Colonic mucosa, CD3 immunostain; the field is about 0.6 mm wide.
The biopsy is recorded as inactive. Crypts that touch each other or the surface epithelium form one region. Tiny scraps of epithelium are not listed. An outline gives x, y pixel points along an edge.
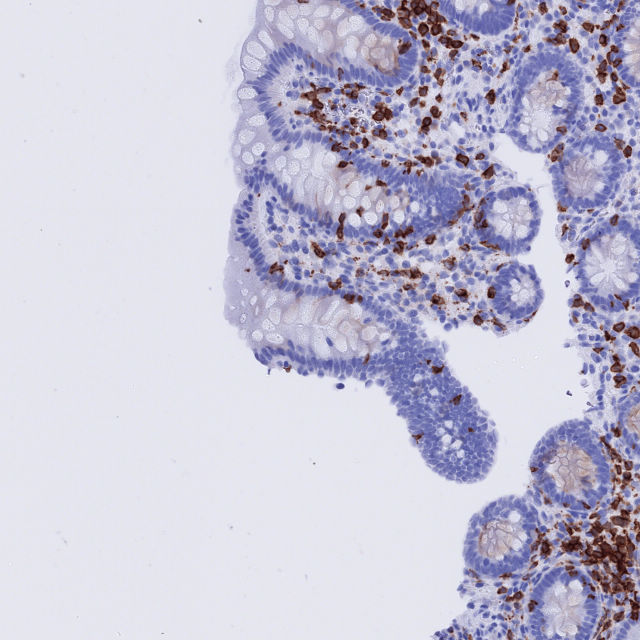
Epithelium:
257,0 239,56 231,157 240,192 227,241 225,317 269,369 382,388 433,472 457,484 483,481 499,436 438,342 371,296 293,278 262,227 261,207 271,196 341,240 427,241 460,221 469,205 461,175 365,156 300,127 282,98 295,71 399,88 418,66 417,41 360,0
426,0 451,22 484,37 502,35 517,16 517,0
561,52 533,55 515,76 507,129 531,154 551,151 570,132 584,101 582,71
631,0 618,20 612,54 621,80 639,88 639,0
528,185 502,189 483,199 474,230 484,245 506,255 528,250 539,234 542,220 540,203
606,136 591,135 572,141 553,161 549,172 560,210 604,206 622,187 626,165 619,146
620,218 589,233 576,253 580,293 607,313 625,309 639,294 639,227
513,263 495,278 488,296 501,315 521,319 540,307 545,293 533,268
521,497 495,500 471,520 464,555 467,564 480,575 509,577 522,570 535,551 537,516
566,421 539,441 530,471 536,489 551,502 574,511 590,510 608,494 613,471 589,428
636,387 617,407 617,431 625,445 639,458 639,387
557,567 544,576 525,607 527,630 533,639 590,639 600,613 597,593 583,573
638,608 634,608 615,631 613,639 639,639
Epithelium makes up about 55% of the tissue, in 13 regions, 7 cut by the border.